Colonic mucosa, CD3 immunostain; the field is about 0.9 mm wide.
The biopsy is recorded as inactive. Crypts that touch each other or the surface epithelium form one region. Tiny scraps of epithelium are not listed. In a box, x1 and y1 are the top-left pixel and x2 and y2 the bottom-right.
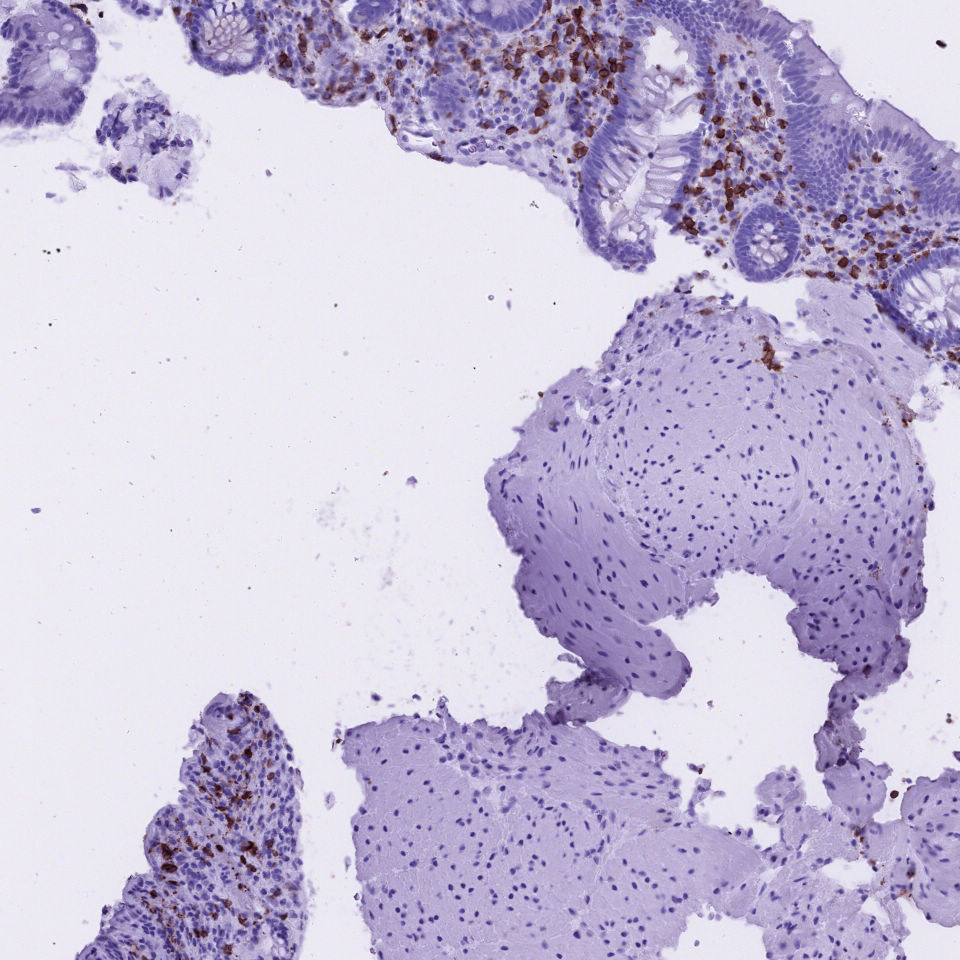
Epithelium makes up about 15% of the tissue, in 9 regions, 6 cut by the border.
Epithelium:
x1=0 y1=0 x2=99 y2=130
x1=94 y1=93 x2=200 y2=201
x1=185 y1=0 x2=267 y2=75
x1=348 y1=0 x2=396 y2=28
x1=429 y1=77 x2=469 y2=121
x1=456 y1=0 x2=544 y2=33
x1=577 y1=0 x2=959 y2=267
x1=733 y1=204 x2=800 y2=283
x1=879 y1=247 x2=959 y2=351